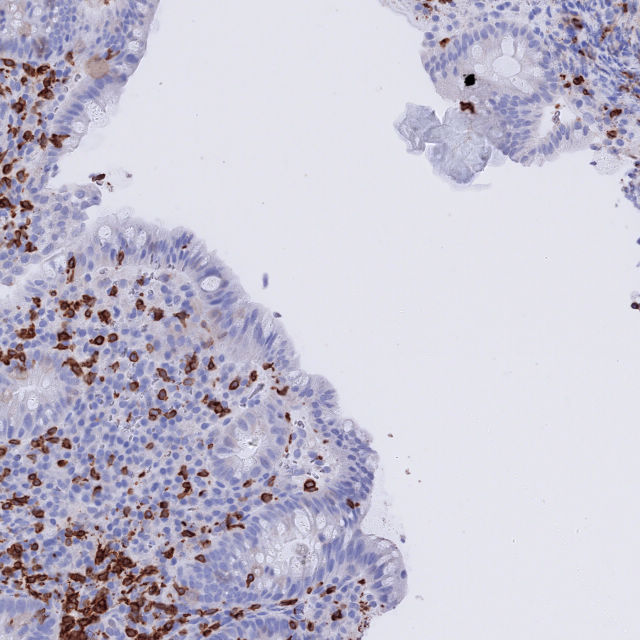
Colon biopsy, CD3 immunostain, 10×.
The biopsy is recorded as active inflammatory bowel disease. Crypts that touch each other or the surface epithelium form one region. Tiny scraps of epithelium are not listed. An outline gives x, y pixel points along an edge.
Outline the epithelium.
0,0 0,58 44,62 68,55 85,72 27,174 24,189 34,214 26,242 0,264 0,285 15,288 0,297 0,317 100,270 182,274 216,340 272,381 269,395 238,416 209,453 217,478 249,485 270,471 288,445 294,410 306,411 311,431 338,468 322,488 267,504 179,567 179,595 203,608 290,605 346,575 364,579 382,613 394,610 408,590 403,556 391,540 364,526 380,457 371,434 341,415 334,386 301,368 284,325 250,300 193,231 115,213 99,217 90,230 87,210 101,204 100,188 49,185 60,173 59,161 88,133 92,114 119,102 146,55 159,0
424,44 421,63 431,82 471,118 478,139 512,161 543,164 591,140 581,119 558,120 539,136 545,108 560,95 561,76 547,46 525,24 501,20; excluding 477,67 485,62 492,53 500,52 503,49 502,44 506,40 510,40 513,48 512,58 519,66 518,74 525,82 526,88 523,89 516,86 507,76 502,76 498,81 479,73
75,361 32,347 27,352 14,352 1,362 0,440 36,436 62,418 81,388 81,371
0,598 0,639 52,638 56,629 56,616 47,602 32,598
298,626 291,620 256,617 226,627 207,639 303,639
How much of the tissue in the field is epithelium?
About 45%.